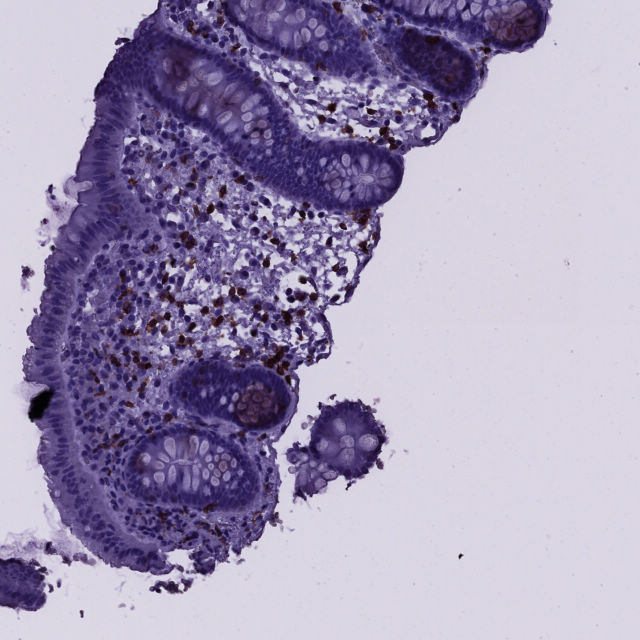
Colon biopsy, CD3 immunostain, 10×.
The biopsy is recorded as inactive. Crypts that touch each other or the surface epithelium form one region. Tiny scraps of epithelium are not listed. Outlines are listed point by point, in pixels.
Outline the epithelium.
(152, 14) (131, 39) (116, 41) (119, 47) (94, 90) (95, 120) (65, 190) (73, 205) (46, 263) (24, 372) (32, 390) (29, 415) (40, 431) (38, 460) (61, 520) (102, 560) (159, 576) (171, 572) (156, 546) (123, 528) (79, 458) (69, 400) (73, 385) (65, 382) (60, 366) (77, 278) (104, 244) (124, 232) (130, 239) (146, 224) (119, 173) (126, 133) (143, 117) (166, 109) (207, 133) (273, 193) (355, 216) (383, 207) (396, 194) (403, 160) (389, 146) (310, 140) (252, 71) (213, 49) (173, 37)
(224, 0) (229, 21) (263, 49) (335, 78) (363, 81) (376, 72) (363, 33) (323, 1)
(375, 29) (375, 45) (403, 72) (439, 96) (462, 99) (472, 91) (475, 64) (464, 51) (440, 36) (427, 35) (391, 18)
(374, 0) (414, 23) (499, 48) (521, 45) (544, 25) (538, 0)
(168, 388) (169, 400) (180, 410) (247, 431) (274, 427) (289, 404) (282, 379) (249, 362) (202, 358) (188, 363)
(127, 458) (127, 488) (145, 502) (242, 512) (259, 493) (259, 476) (249, 457) (220, 435) (193, 426) (158, 431)
(372, 414) (353, 402) (343, 402) (321, 414) (310, 441) (291, 447) (283, 458) (294, 496) (323, 496) (342, 479) (368, 472) (385, 444)
(0, 557) (0, 606) (33, 611) (41, 607) (45, 602) (45, 569) (34, 560)
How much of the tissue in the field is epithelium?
About 45%.